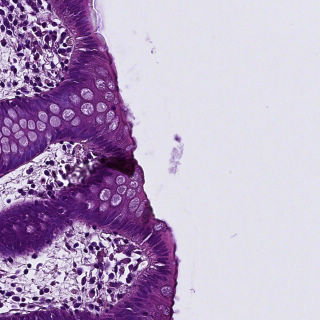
Colon biopsy, H&E, 10×.
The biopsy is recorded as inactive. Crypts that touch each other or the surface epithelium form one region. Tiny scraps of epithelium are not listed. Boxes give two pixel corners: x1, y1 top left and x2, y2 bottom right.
Epithelium:
x1=0 y1=0 x2=175 y2=319
Epithelium makes up about 55% of the tissue, in 1 region, 1 cut by the border.